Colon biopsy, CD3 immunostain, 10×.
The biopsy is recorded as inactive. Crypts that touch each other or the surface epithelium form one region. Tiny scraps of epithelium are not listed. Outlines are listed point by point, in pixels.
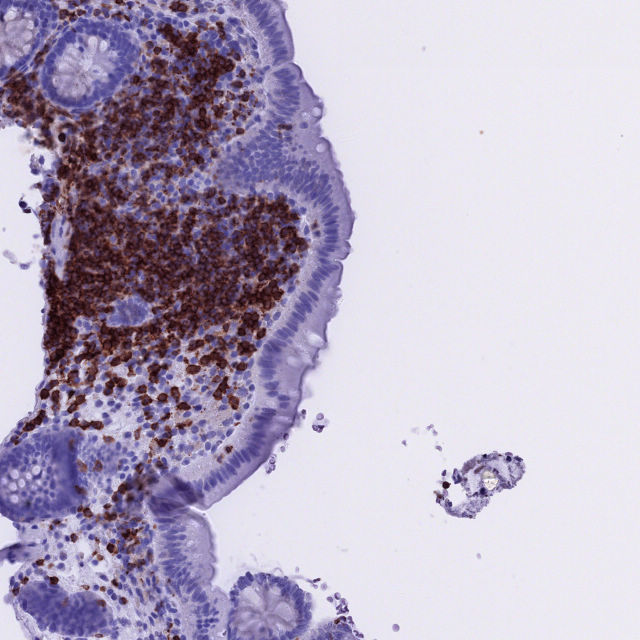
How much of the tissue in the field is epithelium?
About 30%.
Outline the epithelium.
38,0 0,0 0,79 8,79 24,67 48,32 52,12
128,33 100,21 70,28 44,65 42,85 47,94 72,109 113,95 124,78 134,75 140,61 138,46
223,0 246,16 262,46 269,108 262,125 218,164 212,181 234,190 285,190 309,210 317,234 300,288 258,360 259,391 244,426 211,463 177,475 150,500 158,563 192,639 355,639 352,626 341,619 324,622 307,636 314,602 285,576 249,573 228,592 214,583 217,545 204,512 247,480 294,427 306,378 327,353 328,324 342,296 343,262 355,221 349,191 324,134 325,106 295,62 293,33 281,1
149,305 138,298 124,298 116,301 107,309 106,319 115,326 139,324 149,317
92,442 72,430 45,432 0,453 2,515 35,521 80,511 90,489
19,595 21,608 52,633 102,636 112,624 114,614 99,597 70,592 53,580 35,582